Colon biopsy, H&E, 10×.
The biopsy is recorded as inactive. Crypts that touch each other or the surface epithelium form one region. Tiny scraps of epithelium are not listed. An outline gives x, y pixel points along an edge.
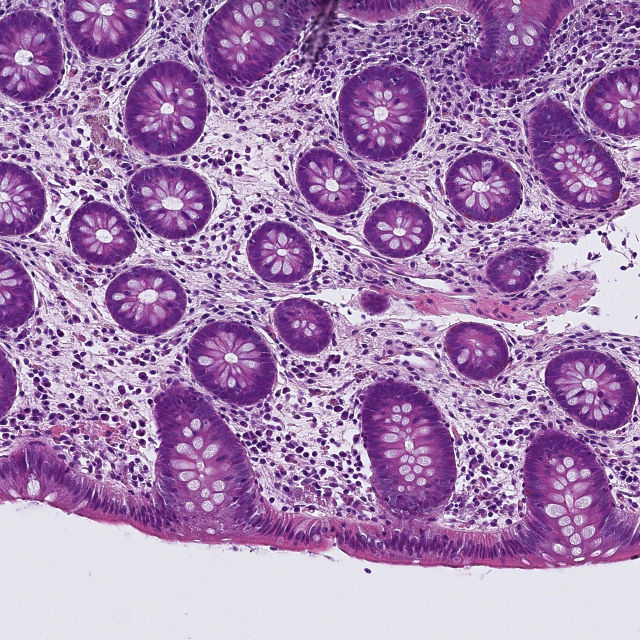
Epithelium:
(17, 11) (0, 22) (0, 90) (15, 101) (31, 102) (58, 83) (64, 52) (49, 19) (33, 11)
(64, 4) (65, 24) (74, 44) (101, 60) (117, 57) (136, 42) (148, 24) (151, 0) (65, 0)
(163, 61) (135, 82) (127, 99) (125, 126) (137, 147) (154, 155) (171, 156) (199, 139) (206, 124) (208, 102) (193, 71) (181, 63)
(205, 54) (220, 80) (246, 86) (290, 52) (314, 15) (347, 13) (381, 22) (452, 6) (481, 24) (481, 41) (466, 69) (474, 83) (493, 87) (535, 68) (562, 19) (591, 0) (228, 0) (205, 28)
(404, 67) (370, 67) (351, 78) (339, 97) (344, 138) (353, 151) (380, 163) (404, 156) (425, 125) (425, 89)
(541, 102) (529, 121) (529, 144) (547, 185) (577, 210) (600, 211) (610, 206) (622, 188) (622, 176) (611, 154) (579, 127) (565, 106) (551, 99)
(637, 67) (616, 69) (604, 75) (585, 97) (584, 110) (589, 119) (610, 134) (626, 138) (639, 136)
(0, 250) (0, 327) (11, 329) (24, 324) (32, 314) (35, 288) (23, 266)
(0, 161) (0, 235) (20, 236) (43, 220) (48, 206) (46, 194) (30, 172) (12, 162)
(85, 204) (74, 214) (69, 225) (69, 237) (75, 251) (81, 258) (97, 266) (111, 266) (128, 258) (134, 252) (137, 240) (126, 218) (112, 206) (102, 202)
(132, 179) (127, 190) (130, 204) (156, 235) (173, 241) (198, 234) (209, 221) (213, 199) (207, 184) (195, 172) (158, 165) (146, 168)
(260, 227) (248, 245) (249, 262) (256, 273) (276, 285) (303, 279) (314, 264) (311, 245) (303, 233) (281, 221) (269, 221)
(308, 152) (296, 167) (296, 180) (306, 200) (331, 217) (356, 211) (365, 198) (366, 188) (355, 169) (332, 150) (317, 148)
(407, 200) (383, 204) (369, 218) (364, 228) (367, 239) (378, 252) (399, 260) (419, 254) (428, 246) (434, 233) (427, 211)
(460, 158) (445, 180) (453, 207) (481, 223) (495, 223) (511, 216) (523, 197) (520, 179) (511, 166) (494, 155) (479, 152)
(545, 250) (536, 247) (511, 248) (499, 254) (488, 264) (487, 277) (498, 290) (504, 293) (513, 294) (523, 291) (534, 280) (538, 271) (547, 263) (548, 253)
(639, 557) (639, 513) (616, 503) (592, 450) (558, 431) (540, 434) (527, 452) (527, 511) (520, 522) (493, 531) (435, 524) (456, 484) (453, 441) (434, 401) (400, 381) (372, 385) (361, 410) (379, 524) (293, 514) (270, 504) (233, 432) (183, 386) (156, 400) (160, 446) (148, 492) (131, 495) (95, 481) (40, 442) (0, 458) (0, 504) (39, 501) (171, 542) (312, 554) (335, 547) (372, 563) (541, 570)
(0, 347) (0, 419) (12, 406) (18, 387) (15, 370)
(110, 285) (105, 304) (118, 324) (130, 332) (158, 335) (173, 328) (185, 312) (183, 288) (161, 269) (135, 267)
(201, 329) (189, 345) (189, 365) (200, 385) (230, 404) (248, 406) (263, 399) (278, 372) (265, 340) (234, 321) (215, 321)
(286, 300) (275, 314) (275, 324) (282, 339) (290, 348) (307, 356) (323, 351) (333, 334) (328, 313) (304, 298)
(358, 300) (360, 308) (366, 313) (374, 316) (386, 312) (391, 306) (390, 299) (377, 291) (369, 291) (362, 295)
(455, 324) (445, 337) (445, 350) (458, 372) (471, 380) (484, 381) (504, 370) (510, 357) (506, 342) (498, 331) (473, 321)
(559, 355) (548, 365) (545, 382) (556, 402) (575, 420) (607, 432) (631, 417) (637, 390) (631, 375) (615, 359) (587, 346)
Epithelium makes up about 45% of the tissue, in 24 regions, 8 cut by the border.